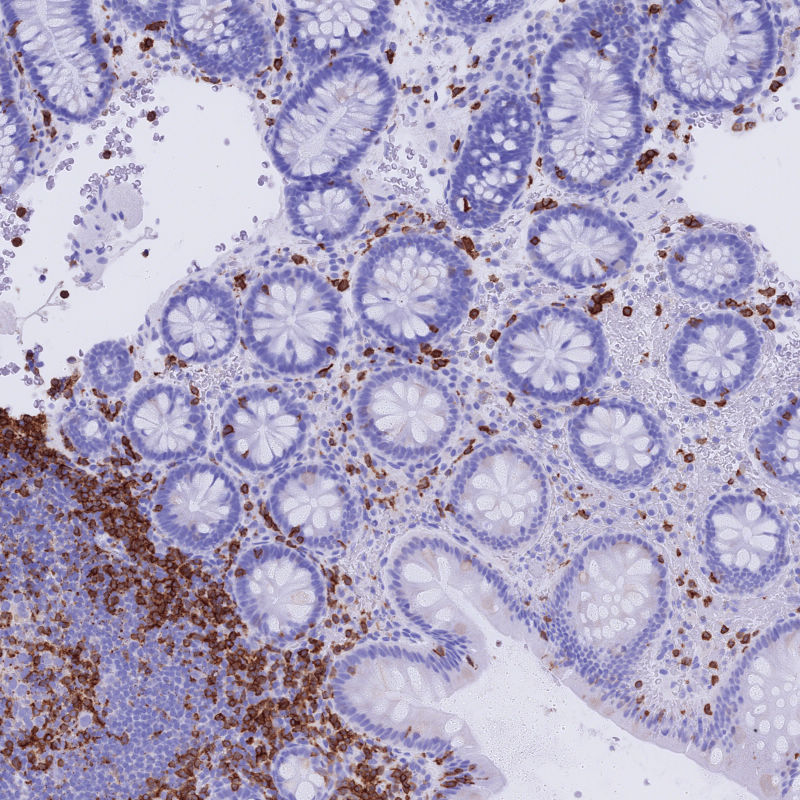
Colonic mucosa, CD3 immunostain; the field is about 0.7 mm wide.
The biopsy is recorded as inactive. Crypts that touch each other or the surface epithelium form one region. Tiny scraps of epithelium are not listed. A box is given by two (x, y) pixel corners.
Epithelium:
(0, 28)-(39, 198)
(0, 0)-(117, 124)
(113, 0)-(271, 77)
(269, 56)-(396, 245)
(286, 0)-(399, 64)
(432, 0)-(529, 32)
(448, 93)-(536, 229)
(539, 0)-(646, 195)
(658, 0)-(777, 111)
(353, 232)-(476, 348)
(526, 204)-(636, 288)
(666, 229)-(757, 301)
(85, 341)-(135, 395)
(159, 281)-(239, 365)
(243, 267)-(346, 375)
(356, 366)-(460, 461)
(495, 306)-(609, 403)
(666, 313)-(762, 400)
(65, 410)-(114, 457)
(126, 384)-(208, 462)
(155, 463)-(242, 550)
(221, 386)-(308, 472)
(269, 464)-(360, 551)
(447, 441)-(551, 554)
(569, 399)-(669, 489)
(703, 494)-(789, 612)
(753, 397)-(799, 492)
(235, 544)-(326, 644)
(327, 531)-(799, 799)
(268, 747)-(340, 799)
(211, 783)-(266, 799)
Epithelium makes up about 45% of the tissue, in 31 regions, 11 cut by the border.